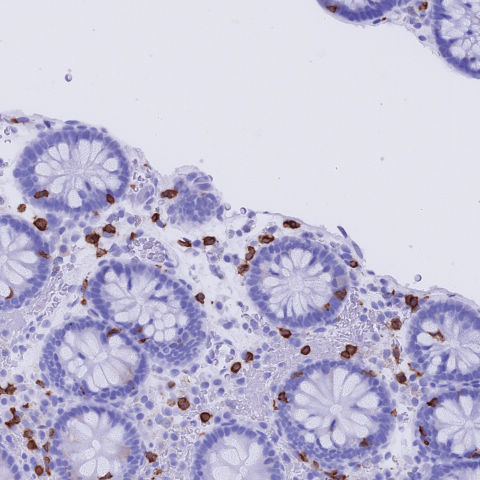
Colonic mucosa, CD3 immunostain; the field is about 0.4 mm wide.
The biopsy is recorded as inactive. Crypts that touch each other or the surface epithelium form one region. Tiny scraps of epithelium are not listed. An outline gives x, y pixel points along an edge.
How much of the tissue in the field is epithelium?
About 55%.
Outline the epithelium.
316,1 323,10 333,16 352,24 362,25 383,18 393,11 400,0
432,0 430,29 439,55 457,72 479,79 479,0
0,215 0,313 29,306 50,276 51,248 30,224
25,147 13,175 38,208 68,215 97,214 119,202 130,185 132,169 126,152 116,139 95,129 64,128
192,172 173,181 177,193 166,207 166,215 173,226 195,230 220,218 224,207 207,177
264,245 243,269 253,305 279,327 308,329 330,321 350,290 336,254 323,244 296,238
177,278 136,259 100,269 87,297 103,319 79,317 49,334 38,364 43,380 69,397 136,396 151,358 167,367 194,361 207,339 206,315
284,383 276,421 301,458 351,461 388,443 395,404 384,381 362,363 323,359 300,367
429,304 408,328 406,350 412,366 435,381 478,381 479,313 454,297
0,444 0,479 27,479 17,457
55,422 49,434 46,466 58,479 137,478 145,443 136,425 122,413 106,406 80,405
193,452 190,479 286,479 283,459 273,445 246,425 216,428
479,389 443,392 417,414 415,428 422,442 449,461 427,479 479,479